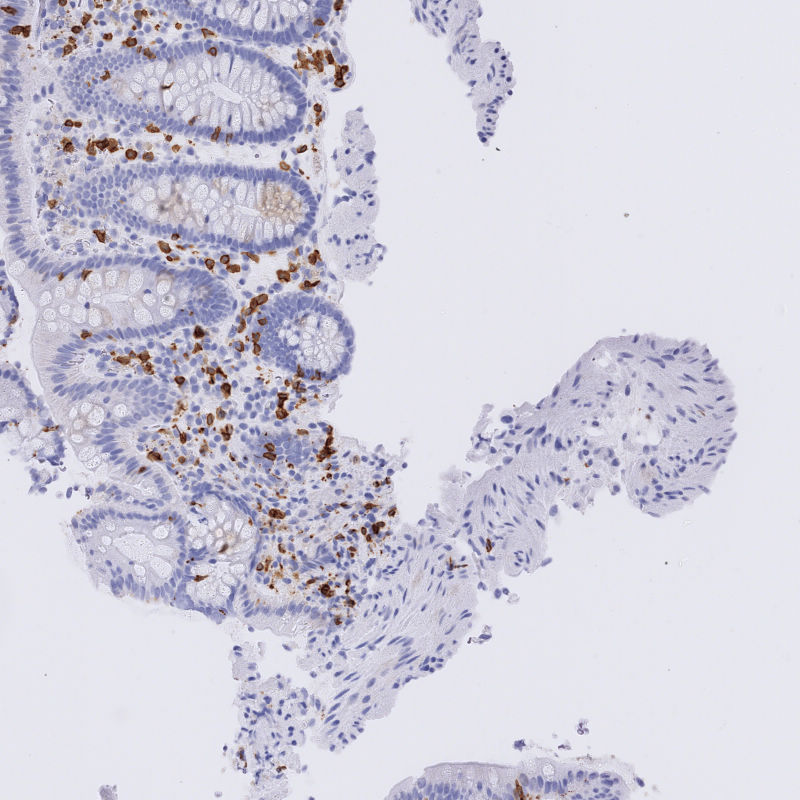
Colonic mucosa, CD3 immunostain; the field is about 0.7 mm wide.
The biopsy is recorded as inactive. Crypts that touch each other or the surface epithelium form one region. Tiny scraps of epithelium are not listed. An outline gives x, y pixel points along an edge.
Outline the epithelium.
0,0 0,226 6,234 0,334 11,335 21,319 11,277 36,310 30,356 43,388 36,394 20,367 0,361 0,435 12,434 18,446 9,454 53,468 27,466 31,488 41,494 59,478 65,441 90,471 108,465 107,481 83,489 100,502 79,510 69,525 96,588 102,583 119,599 128,595 195,611 217,625 231,617 278,636 336,633 343,626 338,614 258,589 270,529 257,509 209,482 180,497 164,471 133,448 135,431 173,414 178,395 150,376 98,379 84,372 101,345 217,327 233,317 239,301 222,279 197,267 118,251 67,258 48,247 36,228 24,148 35,0; excluding 114,539 129,534 143,534 155,548 159,545 171,550 169,554 156,555 171,565 171,572 166,577 160,576 148,561 140,562 127,557 114,545
308,111 295,73 262,52 212,40 96,49 73,59 59,83 80,115 222,146 277,145; excluding 243,88 243,101 241,103 227,102 224,105 226,115 216,121 212,119 211,113 205,114 203,112 200,97 187,102 186,105 193,110 193,114 189,117 185,115 183,99 212,83 230,82
149,0 174,18 210,28 227,38 279,47 299,45 316,37 328,23 334,0
67,196 84,216 225,248 246,261 299,243 319,212 311,187 287,167 224,161 117,164 83,177
266,305 252,329 254,351 264,362 312,383 332,383 348,372 355,332 333,303 294,292
630,789 619,773 599,771 605,762 588,753 569,763 547,756 517,765 440,762 403,779 384,799 629,799
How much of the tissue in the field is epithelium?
About 40%.